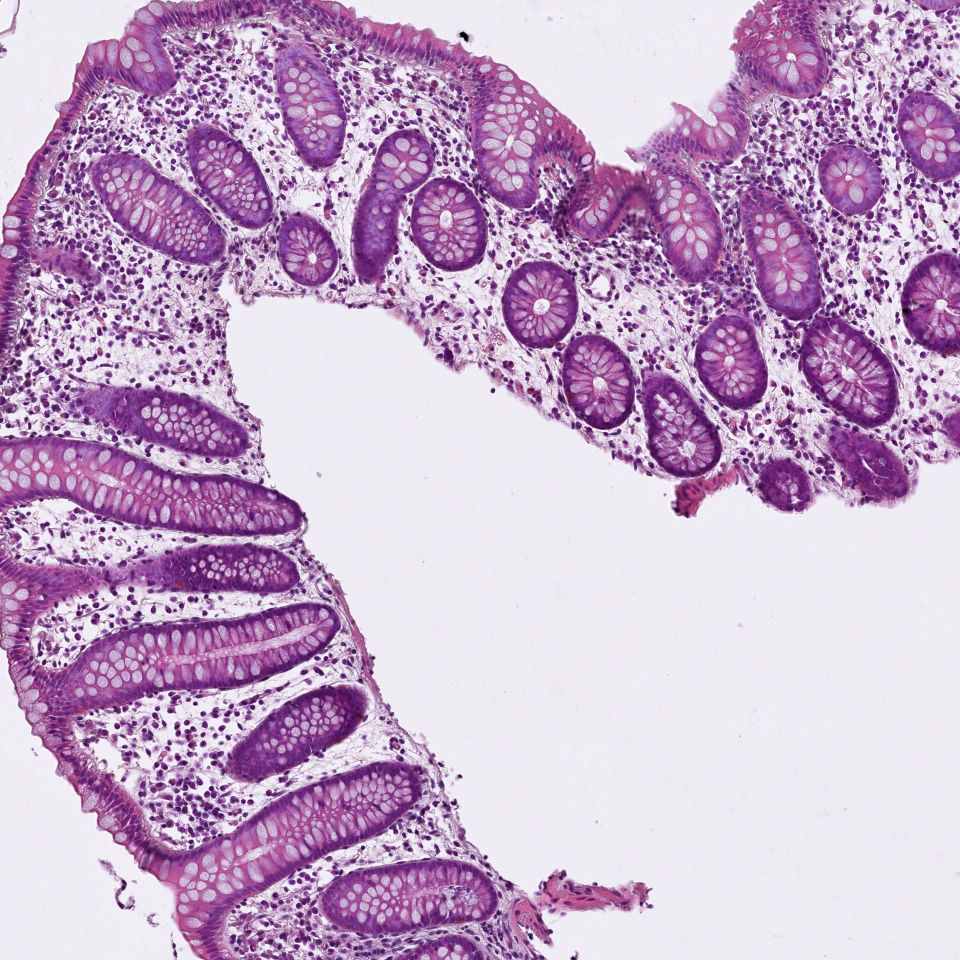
Colonic mucosa, H&E; the field is about 0.9 mm wide.
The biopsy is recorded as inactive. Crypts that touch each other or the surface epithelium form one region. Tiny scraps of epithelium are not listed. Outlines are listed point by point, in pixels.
Epithelium makes up about 50% of the tissue, in 22 regions, 5 cut by the border.
Epithelium:
(0, 379) (18, 335) (25, 287) (33, 269) (83, 280) (93, 274) (90, 263) (78, 255) (39, 252) (35, 247) (36, 213) (55, 157) (76, 122) (105, 89) (126, 87) (160, 96) (174, 86) (175, 74) (166, 52) (170, 35) (187, 37) (270, 16) (298, 31) (346, 39) (405, 67) (450, 76) (469, 94) (475, 164) (495, 200) (517, 210) (530, 206) (540, 190) (542, 167) (566, 168) (573, 184) (559, 214) (576, 234) (604, 238) (626, 213) (643, 211) (656, 227) (675, 273) (686, 282) (699, 283) (715, 271) (725, 235) (712, 199) (688, 161) (727, 162) (739, 156) (754, 106) (766, 95) (801, 99) (817, 93) (829, 72) (820, 37) (822, 20) (855, 0) (766, 0) (736, 30) (735, 72) (709, 106) (715, 124) (674, 101) (671, 105) (680, 120) (655, 132) (641, 148) (625, 150) (632, 161) (643, 165) (633, 172) (600, 163) (583, 133) (508, 66) (475, 56) (432, 32) (358, 17) (353, 9) (330, 0) (153, 1) (134, 15) (122, 38) (101, 40) (86, 49) (69, 97) (59, 106) (52, 130) (7, 206) (0, 245)
(191, 132) (185, 141) (188, 162) (204, 194) (242, 227) (255, 230) (271, 221) (274, 197) (252, 154) (238, 140) (210, 125)
(294, 42) (275, 62) (277, 103) (298, 155) (322, 169) (339, 158) (349, 121) (327, 69) (303, 43)
(917, 92) (901, 104) (900, 139) (913, 164) (937, 181) (959, 174) (959, 116) (938, 97)
(94, 165) (91, 180) (100, 200) (136, 240) (191, 265) (207, 265) (223, 256) (227, 241) (219, 224) (190, 193) (147, 160) (118, 153) (102, 157)
(295, 216) (282, 226) (278, 236) (278, 259) (292, 280) (316, 288) (334, 275) (340, 253) (320, 222) (309, 216)
(415, 129) (399, 130) (383, 142) (355, 212) (353, 266) (370, 285) (384, 274) (393, 257) (400, 215) (408, 195) (415, 190) (412, 238) (432, 265) (455, 273) (480, 263) (489, 233) (483, 208) (473, 193) (454, 179) (428, 180) (436, 156) (425, 135)
(748, 192) (740, 214) (757, 287) (770, 308) (804, 319) (823, 299) (816, 236) (783, 201) (758, 190)
(839, 144) (819, 164) (821, 191) (828, 202) (848, 215) (860, 215) (870, 210) (883, 193) (882, 170) (858, 147)
(939, 253) (911, 272) (901, 308) (905, 326) (920, 345) (953, 356) (959, 353) (959, 258)
(534, 261) (517, 269) (509, 278) (501, 299) (502, 314) (519, 343) (532, 349) (546, 349) (560, 342) (574, 326) (579, 312) (578, 291) (564, 268) (551, 261)
(588, 334) (568, 346) (561, 378) (575, 414) (605, 431) (630, 417) (635, 407) (637, 377) (618, 346) (603, 336)
(650, 377) (643, 393) (650, 454) (662, 470) (678, 478) (707, 474) (722, 454) (715, 426) (678, 381) (667, 375)
(723, 315) (698, 339) (695, 367) (707, 391) (720, 404) (746, 410) (761, 400) (769, 371) (751, 322) (736, 315)
(815, 321) (800, 348) (800, 367) (811, 391) (863, 427) (887, 423) (900, 398) (888, 357) (864, 333) (838, 317)
(0, 434) (0, 646) (26, 720) (83, 808) (96, 814) (98, 827) (174, 893) (178, 929) (194, 954) (241, 959) (226, 941) (233, 908) (331, 852) (382, 834) (420, 799) (416, 771) (399, 762) (359, 766) (289, 793) (231, 833) (172, 850) (83, 747) (78, 718) (163, 692) (227, 691) (285, 673) (330, 646) (339, 615) (326, 603) (303, 602) (241, 618) (143, 624) (97, 640) (73, 664) (53, 671) (35, 658) (33, 629) (57, 603) (122, 587) (274, 595) (297, 584) (298, 568) (282, 552) (250, 543) (196, 546) (123, 569) (25, 565) (8, 546) (5, 519) (24, 503) (66, 499) (150, 530) (257, 538) (298, 529) (303, 512) (279, 491) (239, 476) (179, 473) (97, 441)
(78, 398) (83, 411) (93, 419) (189, 456) (234, 459) (244, 454) (250, 445) (244, 427) (185, 393) (161, 388) (100, 386)
(770, 462) (760, 477) (759, 488) (764, 499) (780, 510) (803, 512) (812, 499) (808, 476) (790, 459)
(830, 438) (830, 449) (836, 461) (873, 500) (891, 503) (909, 491) (908, 477) (900, 459) (883, 443) (863, 434) (844, 431)
(366, 697) (355, 687) (336, 685) (287, 702) (234, 749) (230, 773) (252, 783) (305, 763) (357, 729) (366, 712)
(499, 895) (491, 880) (473, 865) (431, 858) (341, 876) (322, 895) (321, 908) (345, 930) (398, 935) (485, 921) (495, 912)
(480, 946) (466, 937) (449, 935) (430, 940) (395, 959) (486, 959)